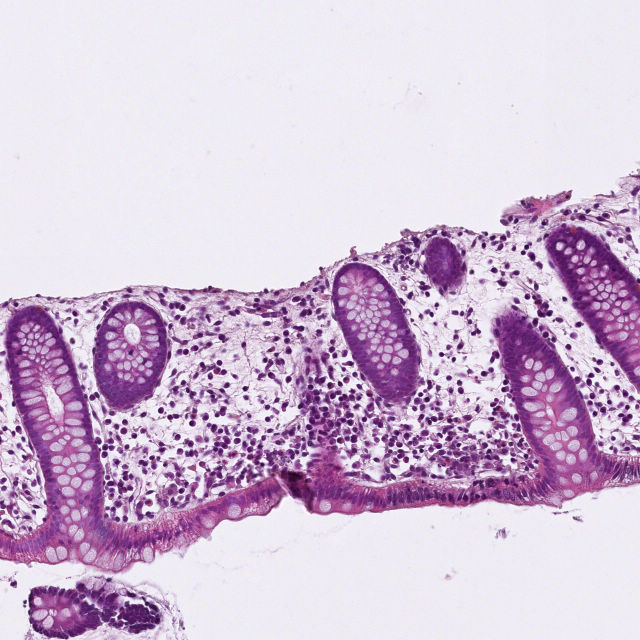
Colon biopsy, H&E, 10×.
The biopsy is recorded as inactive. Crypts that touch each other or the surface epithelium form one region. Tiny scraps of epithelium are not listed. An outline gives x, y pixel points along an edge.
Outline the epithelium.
(440, 238) (428, 246) (424, 268) (434, 284) (448, 291) (461, 284) (466, 268) (454, 244)
(563, 225) (548, 237) (548, 254) (576, 310) (639, 393) (639, 285) (598, 237)
(6, 327) (6, 367) (13, 400) (40, 461) (47, 514) (41, 525) (25, 534) (0, 529) (0, 560) (26, 565) (80, 563) (103, 573) (72, 588) (40, 586) (32, 590) (28, 619) (34, 630) (50, 639) (73, 638) (103, 625) (132, 635) (152, 630) (162, 619) (157, 608) (146, 601) (122, 602) (113, 576) (137, 562) (150, 564) (157, 554) (184, 549) (207, 538) (224, 520) (265, 516) (286, 496) (318, 515) (320, 511) (463, 508) (482, 502) (558, 508) (585, 493) (639, 484) (639, 458) (619, 457) (599, 448) (582, 396) (558, 353) (525, 317) (506, 311) (495, 319) (493, 333) (522, 427) (538, 458) (532, 475) (489, 477) (465, 487) (422, 479) (364, 486) (348, 476) (335, 448) (322, 447) (304, 471) (285, 471) (278, 478) (156, 523) (117, 524) (105, 512) (101, 453) (89, 403) (62, 331) (37, 306) (18, 310)
(143, 301) (116, 305) (103, 318) (95, 339) (93, 369) (97, 386) (107, 402) (117, 409) (128, 408) (152, 394) (168, 360) (170, 343) (166, 322) (157, 310)
(350, 263) (333, 281) (334, 317) (361, 372) (383, 398) (401, 403) (418, 384) (419, 346) (385, 277) (371, 266)
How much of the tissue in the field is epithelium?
About 40%.